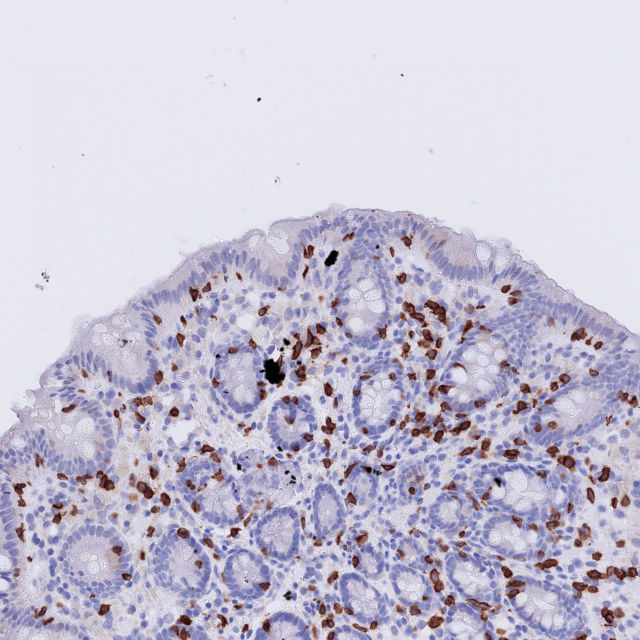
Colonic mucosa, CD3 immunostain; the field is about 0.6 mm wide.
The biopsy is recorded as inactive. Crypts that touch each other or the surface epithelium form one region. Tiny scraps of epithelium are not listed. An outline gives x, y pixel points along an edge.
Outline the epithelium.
(639, 334) (559, 285) (510, 241) (457, 232) (408, 210) (331, 206) (281, 218) (267, 232) (256, 227) (202, 247) (123, 307) (80, 324) (39, 386) (26, 391) (32, 405) (12, 407) (17, 421) (0, 437) (0, 555) (9, 564) (0, 568) (0, 639) (93, 639) (31, 594) (18, 497) (43, 474) (87, 479) (110, 470) (119, 446) (116, 428) (92, 385) (104, 382) (132, 396) (153, 392) (164, 378) (159, 355) (167, 320) (222, 282) (283, 294) (298, 283) (316, 248) (332, 246) (340, 267) (329, 308) (344, 337) (365, 350) (384, 342) (393, 325) (392, 258) (399, 249) (420, 255) (451, 283) (497, 290) (505, 303) (468, 327) (441, 374) (439, 399) (457, 415) (483, 410) (528, 371) (548, 337) (591, 345) (600, 354) (596, 363) (558, 387) (527, 423) (529, 441) (542, 449) (583, 440) (625, 409) (639, 407)
(235, 336) (215, 351) (210, 378) (229, 408) (238, 414) (249, 414) (267, 397) (268, 370) (255, 343)
(392, 356) (380, 357) (368, 365) (352, 389) (353, 423) (370, 437) (381, 435) (395, 426) (407, 402) (405, 370)
(183, 463) (176, 476) (183, 516) (191, 510) (221, 529) (233, 528) (246, 518) (255, 504) (254, 474) (237, 477) (228, 464) (216, 457) (192, 458)
(279, 506) (265, 512) (256, 522) (252, 533) (263, 555) (286, 562) (299, 551) (302, 521) (292, 506)
(286, 395) (273, 404) (267, 417) (266, 431) (277, 449) (297, 453) (313, 441) (318, 430) (318, 417) (310, 401) (302, 396)
(330, 483) (319, 484) (312, 495) (310, 521) (320, 541) (335, 535) (347, 517) (342, 498)
(351, 465) (347, 469) (349, 502) (358, 508) (366, 508) (372, 498) (382, 489) (383, 479) (377, 469) (373, 467) (368, 469) (361, 465)
(428, 508) (430, 524) (448, 537) (462, 535) (490, 508) (479, 541) (504, 559) (541, 562) (550, 529) (576, 513) (584, 491) (571, 471) (495, 462) (475, 470) (468, 488) (452, 485)
(85, 523) (62, 543) (58, 553) (60, 568) (82, 595) (93, 600) (115, 599) (133, 580) (132, 555) (116, 530)
(171, 529) (151, 553) (149, 572) (153, 583) (179, 600) (198, 600) (205, 595) (209, 585) (211, 560) (189, 532)
(154, 637) (154, 639) (212, 639) (199, 626) (182, 621) (163, 629)
(238, 547) (225, 560) (221, 578) (231, 596) (242, 601) (254, 601) (267, 591) (272, 574) (261, 556) (247, 548)
(253, 639) (313, 638) (309, 626) (301, 617) (293, 612) (280, 611) (262, 622)
(326, 639) (369, 639) (365, 633) (347, 625) (337, 627) (330, 632)
(368, 545) (355, 555) (356, 569) (340, 579) (339, 593) (348, 615) (363, 625) (377, 628) (388, 618) (388, 597) (378, 586) (386, 563) (383, 554)
(405, 540) (399, 553) (402, 561) (391, 568) (389, 580) (401, 607) (422, 616) (434, 608) (435, 586) (423, 549) (416, 540)
(452, 553) (445, 562) (445, 573) (461, 601) (445, 617) (447, 638) (496, 639) (488, 610) (498, 603) (502, 592) (498, 572) (479, 555)
(505, 588) (505, 594) (518, 618) (540, 635) (557, 639) (584, 639) (589, 633) (584, 604) (578, 596) (557, 584) (531, 576) (514, 578)
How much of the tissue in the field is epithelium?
About 50%.